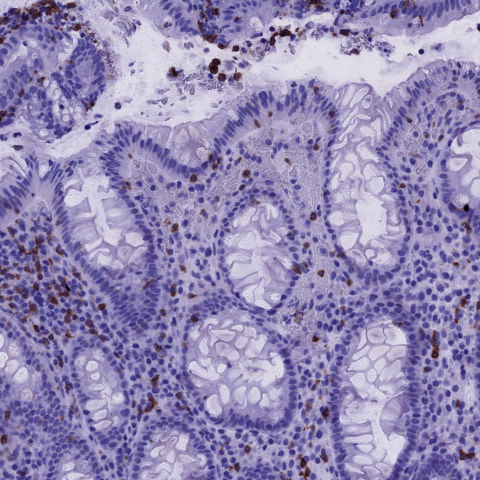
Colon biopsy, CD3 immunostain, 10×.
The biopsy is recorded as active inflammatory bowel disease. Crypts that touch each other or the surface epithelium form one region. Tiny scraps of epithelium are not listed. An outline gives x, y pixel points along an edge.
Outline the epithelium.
(0, 48) (0, 129) (16, 118) (25, 128) (0, 176) (0, 226) (46, 201) (72, 259) (138, 337) (160, 306) (153, 232) (133, 198) (132, 167) (193, 182) (238, 140) (275, 120) (320, 126) (324, 221) (350, 274) (374, 288) (407, 265) (413, 237) (397, 152) (429, 100) (463, 91) (467, 121) (452, 133) (436, 175) (441, 200) (479, 243) (479, 62) (431, 61) (383, 94) (365, 81) (268, 79) (200, 121) (105, 122) (85, 148) (56, 156) (54, 143) (81, 127) (106, 94) (102, 53) (81, 35) (21, 28)
(120, 0) (131, 14) (165, 39) (185, 44) (201, 33) (195, 17) (179, 0)
(218, 42) (230, 48) (275, 21) (286, 20) (291, 14) (290, 0) (219, 0) (216, 15)
(335, 27) (343, 32) (354, 26) (387, 38) (424, 38) (479, 14) (479, 0) (342, 0)
(261, 179) (221, 221) (216, 253) (226, 288) (187, 312) (180, 374) (197, 408) (215, 425) (270, 433) (287, 428) (297, 414) (300, 376) (272, 319) (301, 280) (301, 230) (276, 183)
(0, 312) (0, 403) (40, 436) (43, 479) (106, 479) (41, 356)
(84, 335) (72, 346) (71, 379) (87, 425) (103, 447) (112, 448) (122, 438) (131, 416) (129, 382) (109, 348)
(403, 305) (367, 306) (334, 349) (327, 406) (342, 479) (399, 479) (423, 428) (422, 340)
(141, 431) (130, 479) (218, 479) (212, 453) (182, 421) (171, 416) (152, 418)
(238, 478) (238, 479) (281, 479) (281, 477) (271, 467) (260, 461) (258, 461) (255, 466) (248, 470) (244, 475)
(414, 477) (414, 479) (464, 479) (463, 473) (456, 463) (445, 455) (431, 457)
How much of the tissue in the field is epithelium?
About 55%.